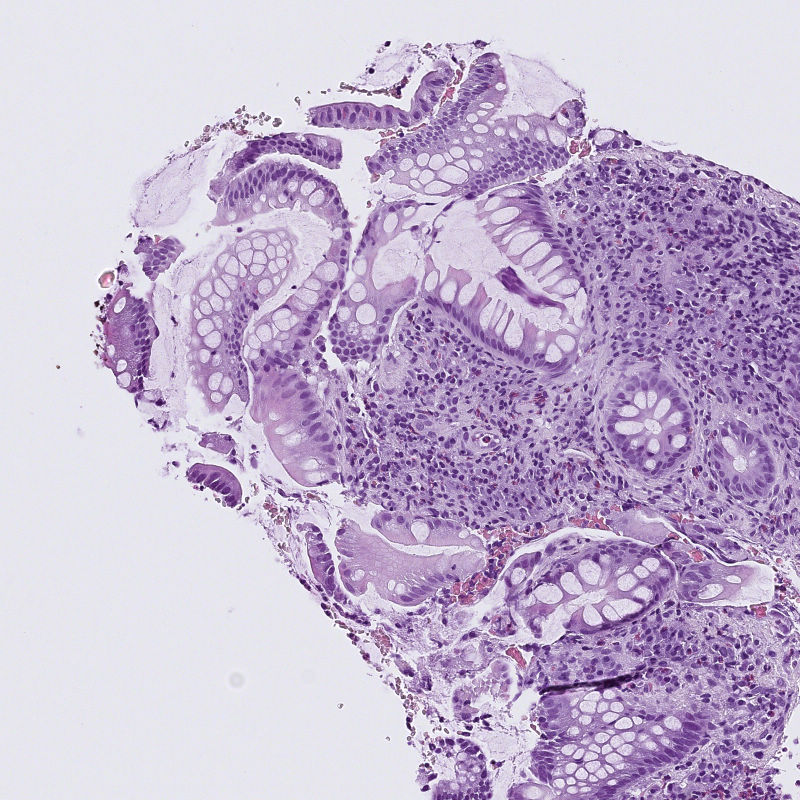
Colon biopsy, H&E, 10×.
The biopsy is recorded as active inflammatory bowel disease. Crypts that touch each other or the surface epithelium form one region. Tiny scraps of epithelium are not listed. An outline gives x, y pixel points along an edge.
Epithelium:
309,110 311,125 345,130 405,129 428,119 414,132 382,142 365,158 371,181 392,172 392,184 416,193 475,202 477,219 487,221 511,259 497,276 505,290 536,309 557,310 562,318 569,310 567,300 588,281 554,226 539,182 548,171 565,166 584,141 595,153 629,152 642,145 627,130 591,128 583,139 587,118 581,96 565,101 548,117 498,117 510,88 494,52 472,64 456,96 445,93 455,73 441,62 422,79 408,110 364,101
174,236 151,237 146,235 138,239 134,253 141,258 141,269 144,274 153,281 160,273 164,273 169,269 184,249 181,242
212,183 209,197 217,207 213,226 300,204 340,232 307,278 313,285 312,302 293,294 252,320 297,266 299,241 285,226 237,236 194,284 198,301 192,304 190,334 196,342 189,352 197,387 217,409 233,397 247,405 286,471 305,487 327,485 338,475 331,424 298,370 324,321 331,350 354,367 359,361 377,361 395,314 415,297 489,349 550,378 566,373 579,353 584,330 580,326 573,331 543,330 526,321 519,342 510,343 514,311 507,303 495,303 481,283 463,303 463,290 472,278 451,264 445,273 437,266 431,249 441,244 443,230 433,221 413,222 418,202 395,201 377,209 352,249 353,224 335,184 297,162 258,161 277,152 337,169 342,143 330,135 280,132 260,137 236,154; excluding 408,232 422,251 423,278 410,276 403,281 378,288 372,280 372,270 379,250 399,235
126,283 111,297 103,359 116,377 127,376 127,390 138,394 151,378 153,346 160,333 150,306 133,295
643,370 624,375 615,385 604,419 624,461 656,480 688,458 695,432 691,410 665,376
799,334 790,352 790,376 786,381 786,389 789,394 791,404 791,413 799,424
186,472 188,481 202,485 221,496 224,507 234,508 241,503 243,494 241,485 226,468 214,464 196,463
200,441 202,447 210,446 213,450 224,455 227,462 232,465 241,467 244,465 244,453 240,451 238,443 231,435 221,435 215,432 205,433
755,569 748,551 712,521 680,522 643,504 601,508 598,518 617,539 597,543 534,582 544,553 525,554 506,571 503,605 485,616 489,632 502,639 518,632 518,614 540,641 544,624 561,609 566,632 592,636 640,618 671,588 692,604 731,601; excluding 605,590 606,593 604,598 600,602 594,603 592,606 599,614 602,621 599,624 592,625 585,620 585,607 583,605 575,605 572,603 572,601 580,597 582,594
728,421 713,440 710,451 712,474 736,499 763,498 777,473 770,448 758,433 741,421
297,526 315,578 341,603 350,594 364,595 373,584 382,598 403,607 416,606 449,583 465,582 489,560 480,536 436,513 378,514 371,525 383,539 343,518 335,534 341,556 336,566 321,529 312,522; excluding 390,543 393,542 405,546 415,546 416,545 435,546 436,547 448,547 449,546 457,546 460,547 461,546 468,546 471,548 471,550 470,551 463,551 459,553 455,553 449,556 443,553 434,554 429,556 423,556 422,555 409,554 400,551 391,546
440,740 439,745 455,761 454,776 441,780 433,788 432,798 489,799 493,784 486,765 487,758 479,746 465,738
465,686 454,691 452,702 454,704 453,708 455,711 455,719 458,722 463,720 469,723 471,721 471,716 478,711 477,709 471,707 470,703 473,702 478,696 469,687
507,799 620,799 682,760 714,713 701,701 667,712 637,707 604,684 555,686 541,695 529,772
Epithelium makes up about 40% of the tissue, in 14 regions, 3 cut by the border.